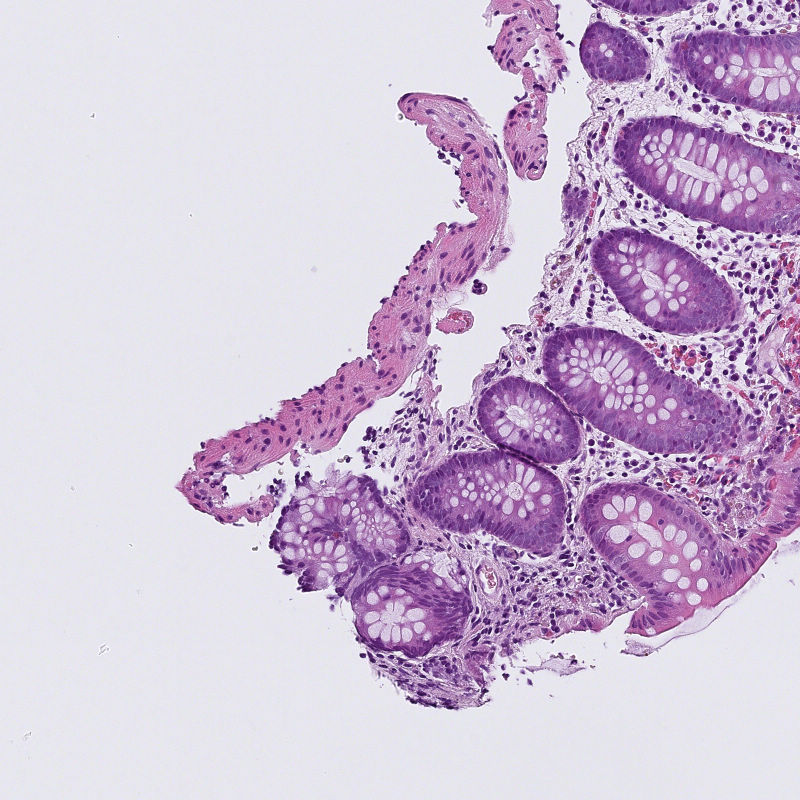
Colon biopsy, H&E, 10×.
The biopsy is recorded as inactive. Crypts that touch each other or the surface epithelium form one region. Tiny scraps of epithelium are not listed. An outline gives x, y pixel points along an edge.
Epithelium:
593,23 579,45 580,61 588,74 613,85 636,82 649,65 644,46 622,28 606,22
598,0 618,11 638,17 665,17 686,10 699,0
618,133 614,161 667,208 735,232 782,235 799,228 793,156 677,116 643,116; excluding 674,161 677,159 690,161 697,167 712,174 716,180 714,182 701,180 697,177 683,172 674,165
672,50 673,64 718,100 768,115 799,116 799,31 707,31 689,36
568,183 562,189 564,196 562,208 565,212 563,217 565,220 576,220 585,213 592,199 590,192 586,188 573,186
593,246 592,264 620,304 658,332 687,336 717,331 742,315 742,305 727,281 675,243 621,227
757,425 665,370 618,331 561,330 542,356 553,391 516,376 490,387 477,419 496,448 442,461 408,499 416,515 445,531 488,533 543,556 555,549 567,508 563,485 547,466 575,457 582,442 568,405 604,433 661,455 721,456 749,444
300,477 270,545 301,588 332,585 350,603 360,640 377,651 415,659 458,640 474,607 465,571 447,578 417,560 407,523 367,475 352,475 331,495 311,474
799,451 772,508 739,544 721,540 688,506 637,482 606,483 585,498 585,533 642,597 627,634 650,638 736,594 778,542 799,528
Epithelium makes up about 40% of the tissue, in 9 regions, 4 cut by the border.